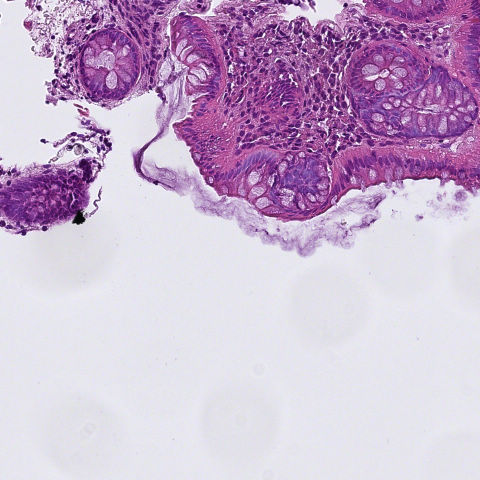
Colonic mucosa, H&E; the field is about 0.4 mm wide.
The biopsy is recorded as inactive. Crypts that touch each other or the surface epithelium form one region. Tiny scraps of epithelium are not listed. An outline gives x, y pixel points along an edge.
Epithelium:
111,27 93,33 78,51 81,83 91,98 99,102 115,102 131,93 143,64 142,53 132,38
171,24 171,52 187,68 185,92 194,97 188,116 173,126 206,184 220,196 245,200 264,217 302,222 324,214 351,190 435,179 479,189 479,136 457,153 362,147 330,160 317,152 261,147 232,156 229,135 218,117 226,70 216,38 202,19 180,13
281,65 270,73 260,96 260,102 270,113 283,118 292,116 300,110 304,94 296,84 291,70
362,0 402,22 454,18 458,24 451,69 396,42 370,45 352,59 346,82 366,129 405,143 469,132 479,120 479,0
91,162 82,159 48,174 23,177 0,192 0,211 28,226 69,219 89,202 89,188 95,181
Epithelium makes up about 45% of the tissue, in 5 regions, 3 cut by the border.